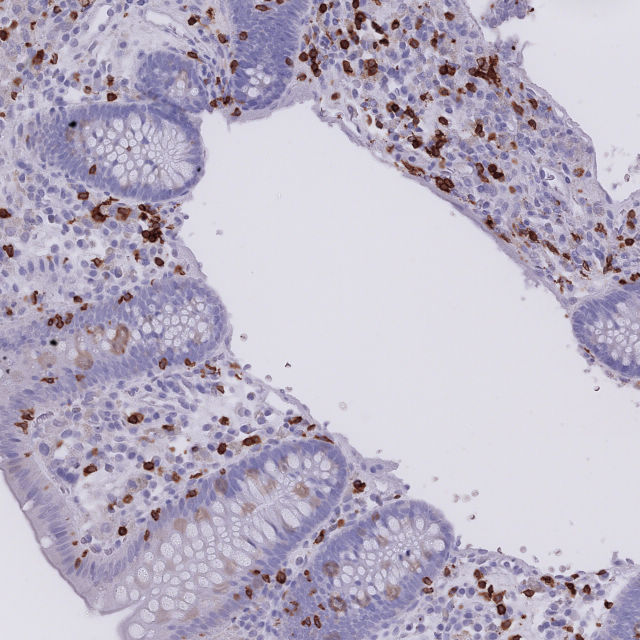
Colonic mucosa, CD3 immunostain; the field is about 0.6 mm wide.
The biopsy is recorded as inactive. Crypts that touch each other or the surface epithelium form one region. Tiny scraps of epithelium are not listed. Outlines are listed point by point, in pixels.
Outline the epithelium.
(209, 84) (190, 58) (156, 50) (135, 72) (141, 103) (51, 109) (14, 132) (33, 158) (125, 201) (164, 204) (192, 192) (206, 174)
(223, 0) (231, 29) (233, 101) (249, 115) (273, 112) (295, 79) (312, 0)
(482, 14) (484, 23) (491, 29) (496, 29) (513, 19) (524, 20) (528, 15) (528, 9) (523, 0) (497, 0) (486, 6)
(190, 276) (0, 323) (3, 482) (46, 563) (87, 608) (123, 616) (120, 639) (204, 639) (223, 629) (330, 518) (351, 477) (334, 443) (286, 441) (200, 479) (114, 555) (84, 546) (74, 510) (34, 457) (32, 425) (89, 392) (214, 354) (228, 309)
(585, 298) (572, 313) (570, 327) (579, 346) (622, 378) (639, 380) (639, 277)
(454, 526) (434, 505) (401, 499) (336, 534) (289, 589) (281, 639) (373, 638) (436, 582) (454, 550)
(639, 571) (616, 597) (595, 639) (639, 639)
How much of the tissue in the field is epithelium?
About 40%.